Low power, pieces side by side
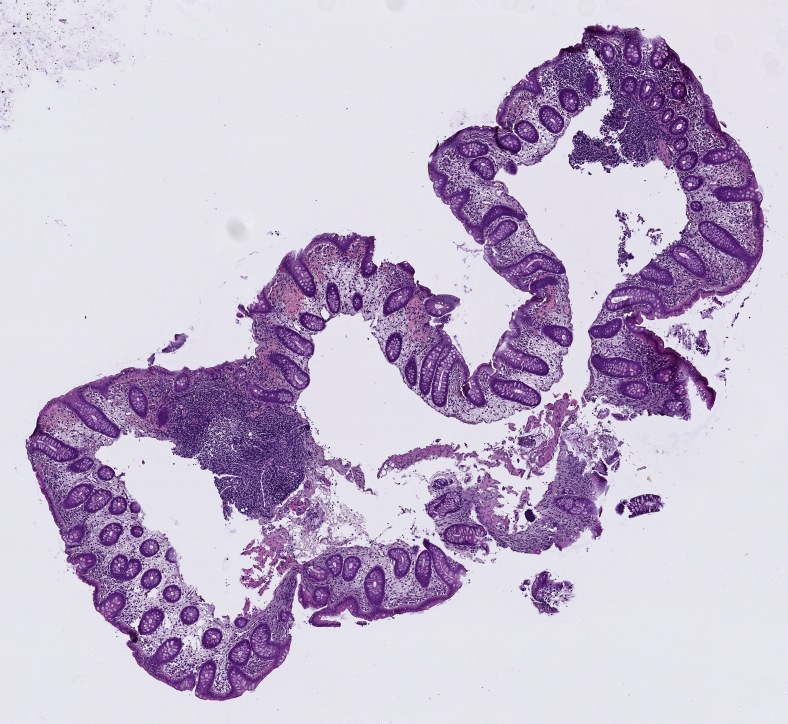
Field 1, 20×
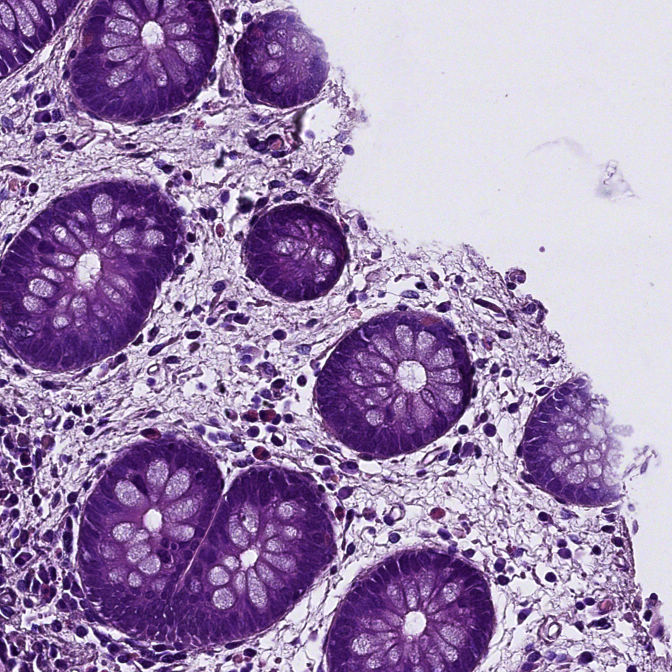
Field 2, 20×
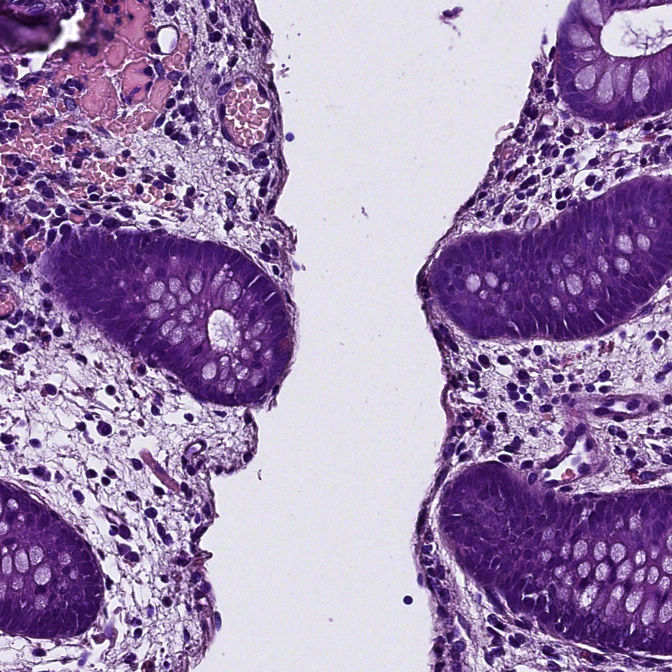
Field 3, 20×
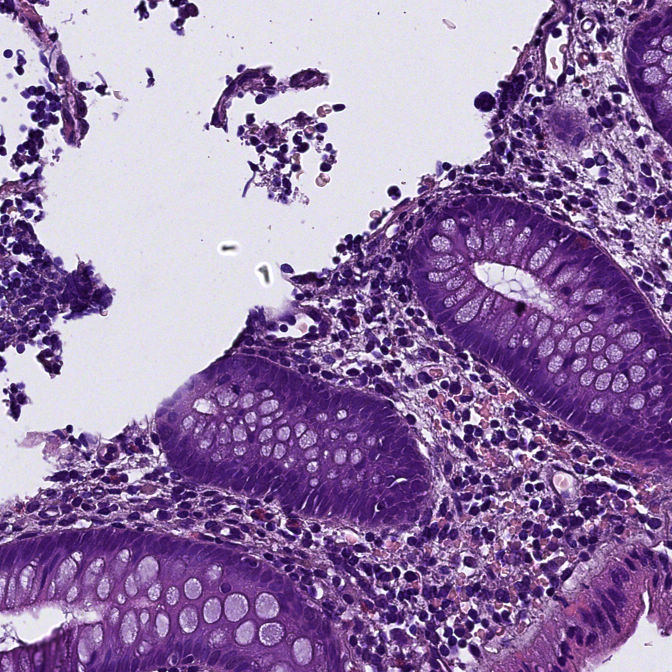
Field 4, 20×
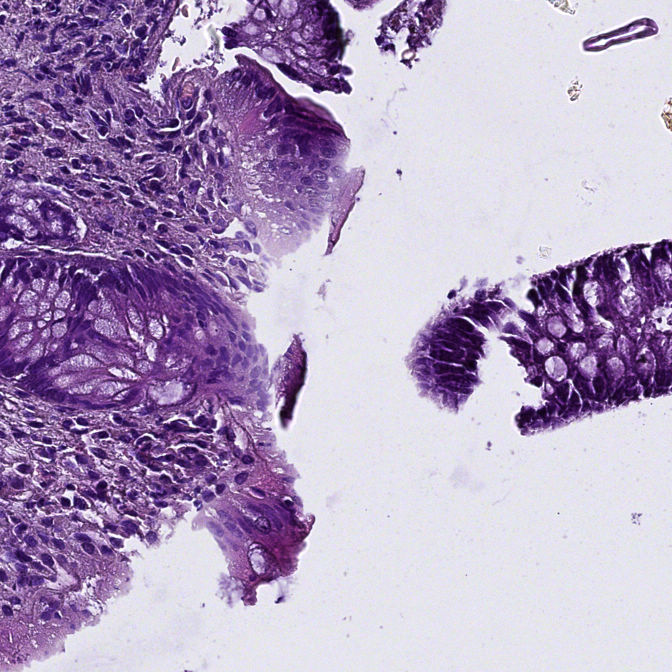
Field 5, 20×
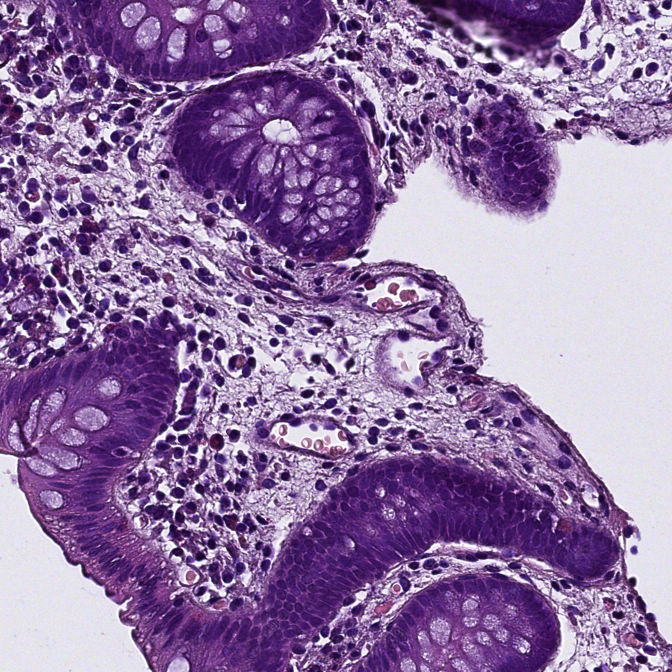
Endoscopic colon biopsy, H&E.
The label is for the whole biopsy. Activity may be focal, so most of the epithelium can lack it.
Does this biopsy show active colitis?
Colonic mucosa without active inflammation.